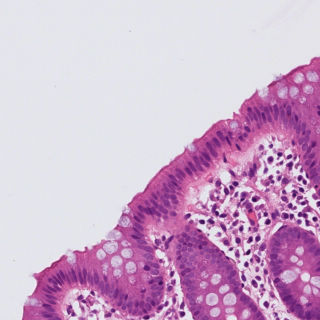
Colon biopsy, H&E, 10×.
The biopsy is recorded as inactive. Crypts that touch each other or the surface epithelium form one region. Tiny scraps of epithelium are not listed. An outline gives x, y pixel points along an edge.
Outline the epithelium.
319,55 195,140 133,199 106,239 44,270 22,319 65,319 73,291 93,291 127,316 147,315 160,306 166,289 158,251 173,258 194,319 267,319 244,291 234,263 190,218 188,205 223,166 234,167 266,137 294,148 319,198
286,226 268,244 267,263 272,281 293,315 299,319 319,319 319,242 308,231
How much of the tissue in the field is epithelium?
About 65%.